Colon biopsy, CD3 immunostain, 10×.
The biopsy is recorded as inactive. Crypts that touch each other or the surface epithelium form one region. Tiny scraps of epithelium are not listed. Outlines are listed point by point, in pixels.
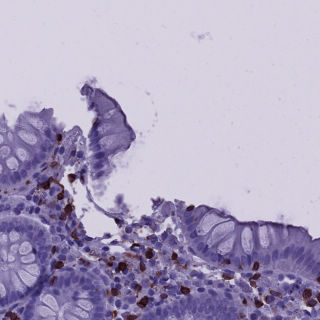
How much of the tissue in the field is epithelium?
About 45%.
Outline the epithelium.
51,110 26,110 11,125 0,119 1,187 22,182 56,149 63,128
88,87 85,95 93,112 89,133 90,180 94,194 100,198 107,190 117,160 134,141 135,132 112,97 99,88
0,222 0,308 25,301 22,319 105,319 103,290 96,279 73,270 49,272 52,242 42,226 24,219
177,205 181,230 208,263 240,271 274,269 319,282 319,237 302,226 243,221 205,204
243,313 232,297 212,293 188,296 135,319 243,319